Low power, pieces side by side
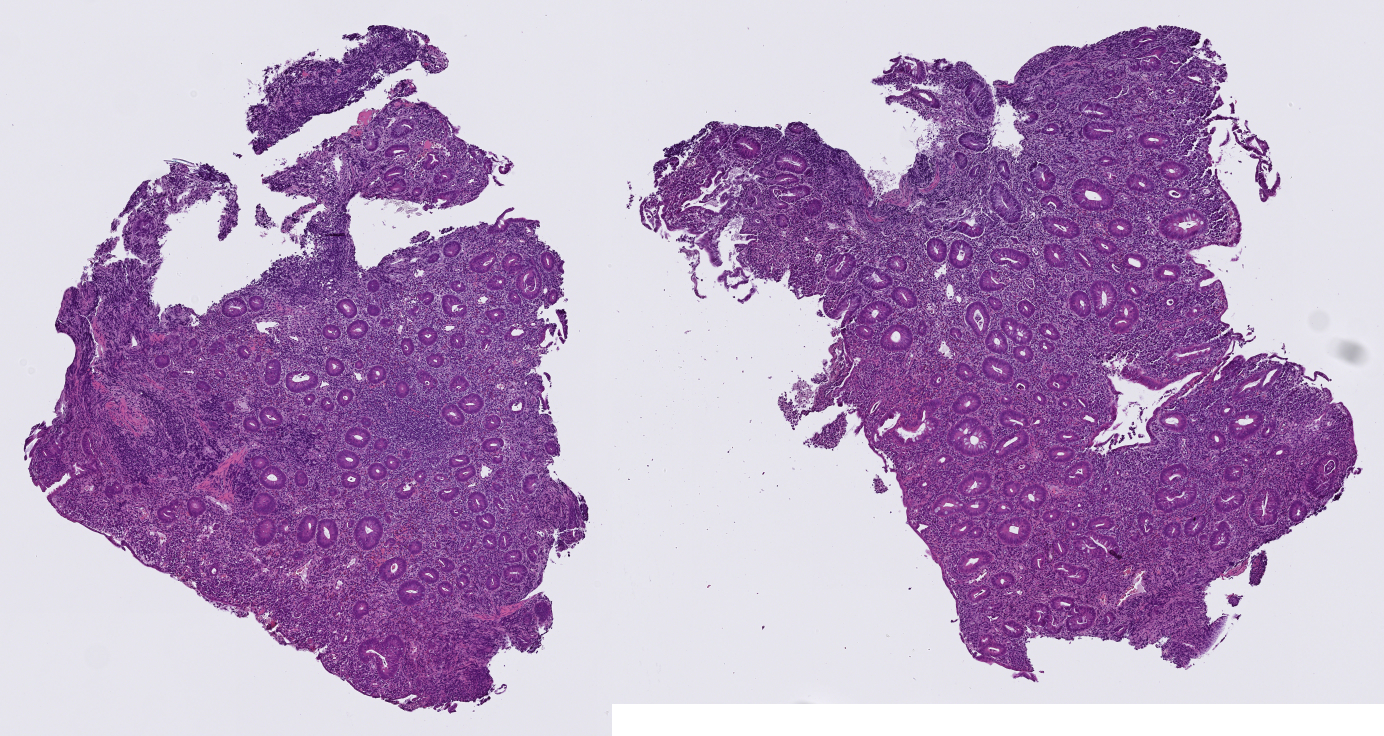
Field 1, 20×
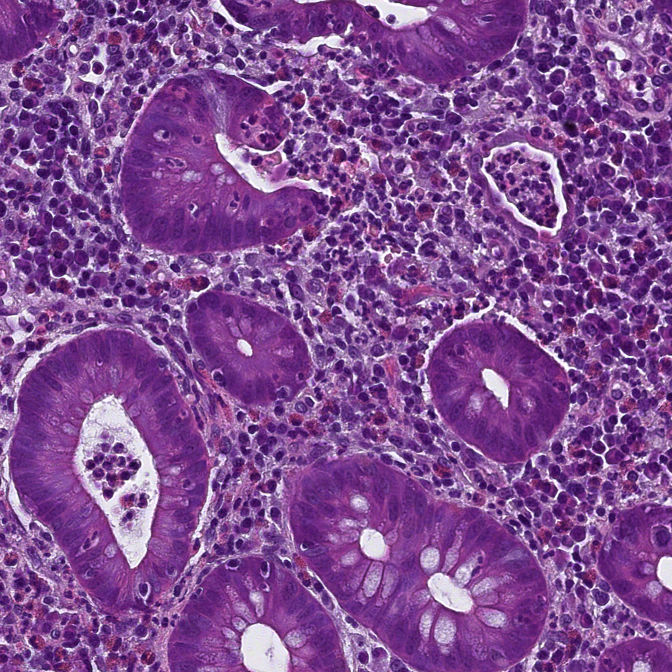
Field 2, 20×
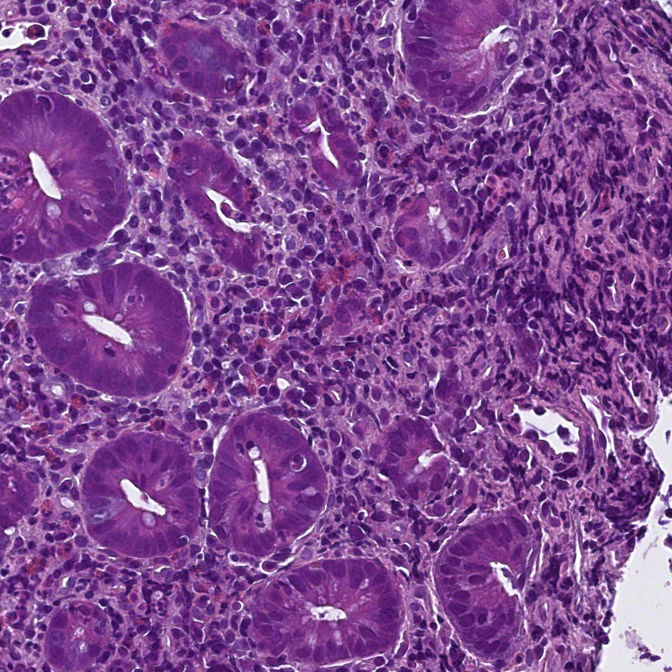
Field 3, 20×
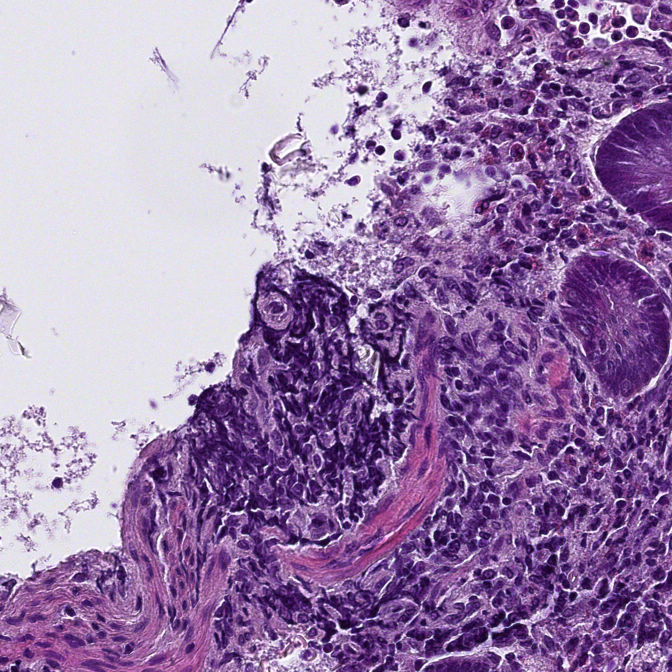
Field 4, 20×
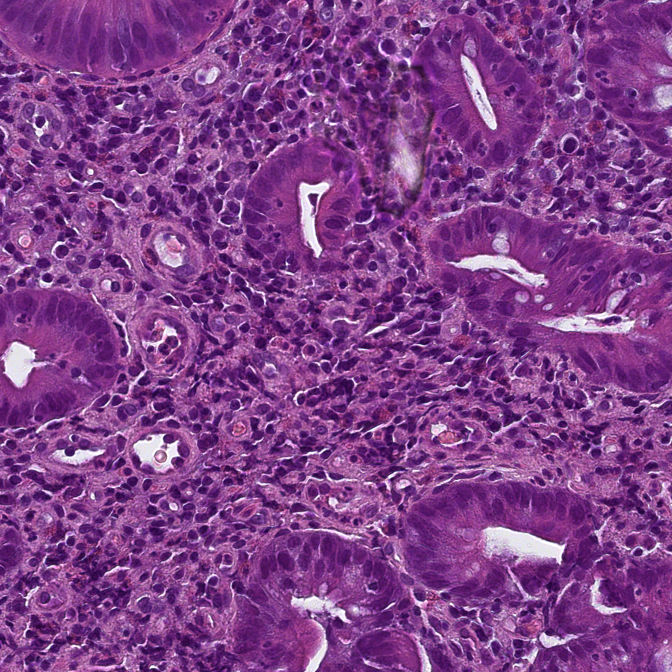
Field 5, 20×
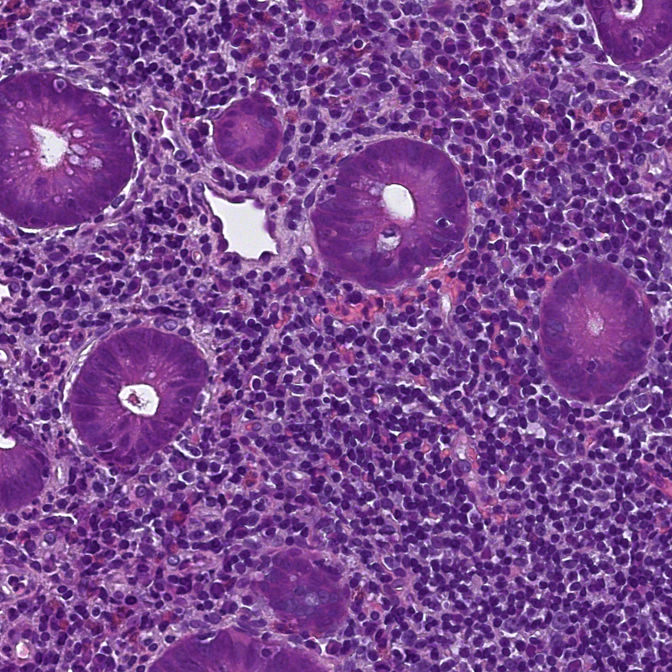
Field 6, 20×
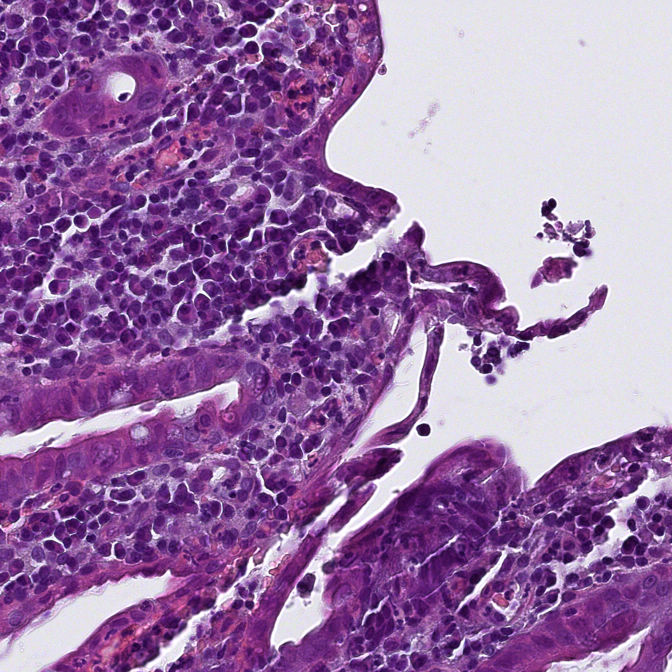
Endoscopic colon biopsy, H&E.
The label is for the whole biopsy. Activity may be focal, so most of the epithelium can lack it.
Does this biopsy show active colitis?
Colonic mucosa with active inflammation (intraepithelial neutrophils), in inflammatory bowel disease.